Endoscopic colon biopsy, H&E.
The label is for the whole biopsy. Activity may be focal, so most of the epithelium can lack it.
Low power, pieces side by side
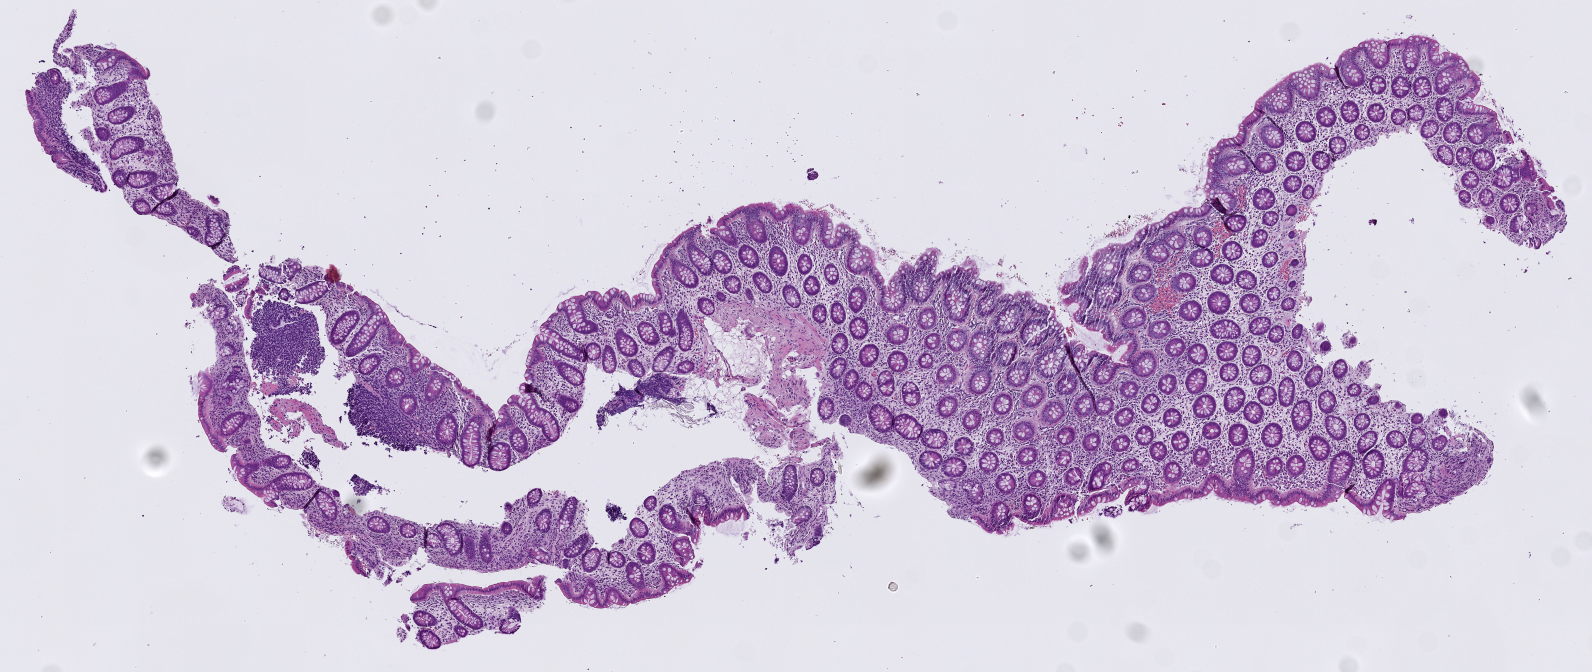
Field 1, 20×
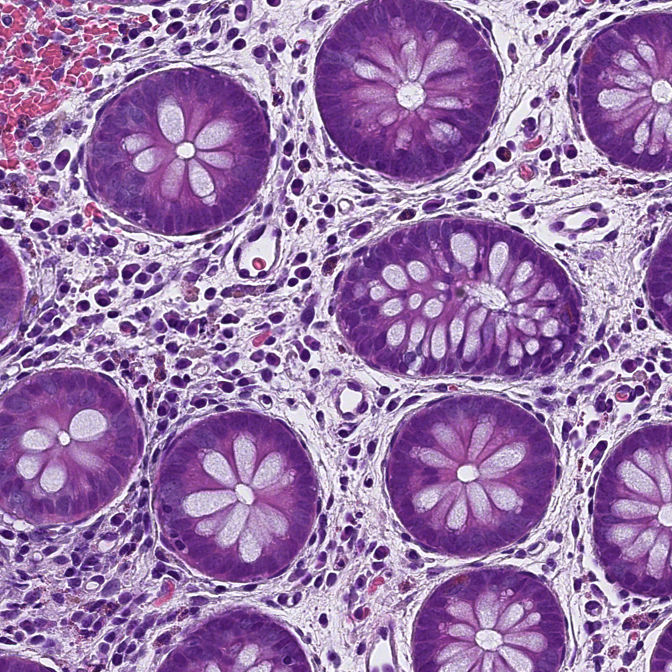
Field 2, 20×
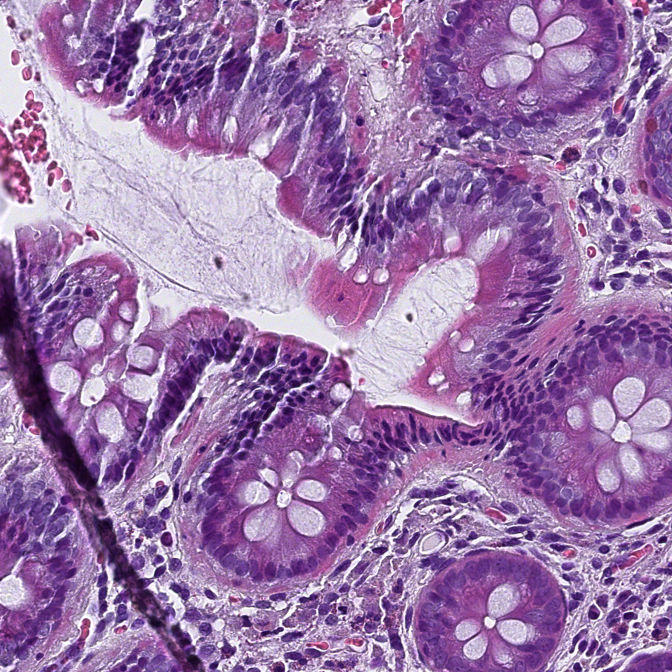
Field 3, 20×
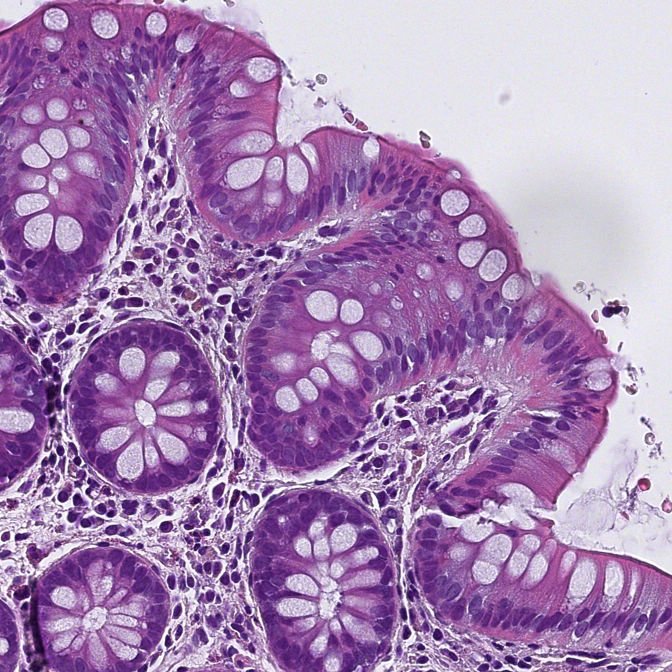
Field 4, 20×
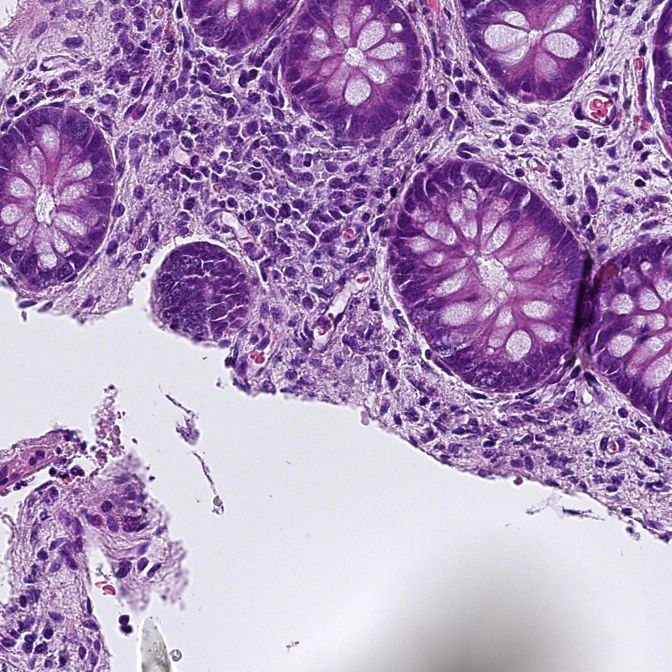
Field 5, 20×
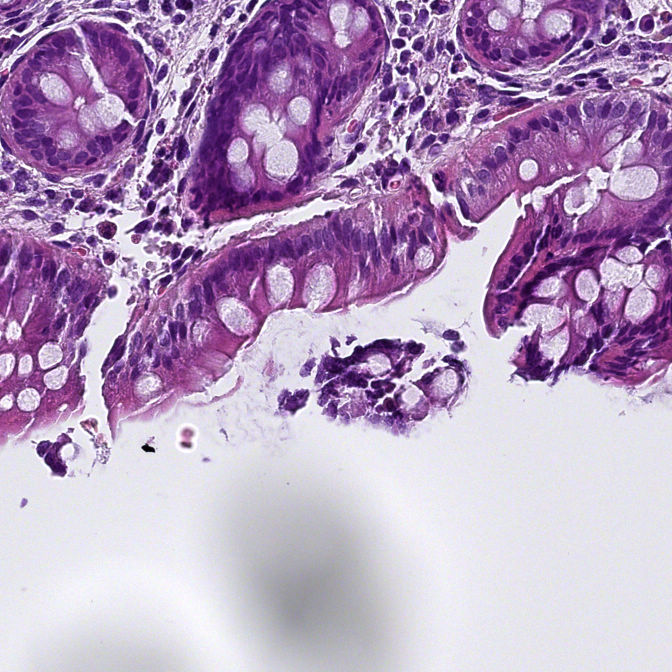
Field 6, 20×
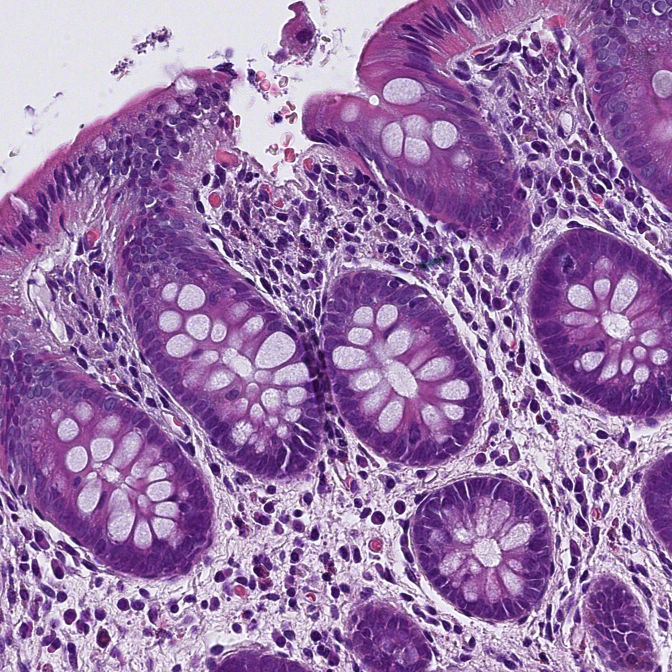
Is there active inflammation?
Inactive: the epithelium is free of neutrophils.